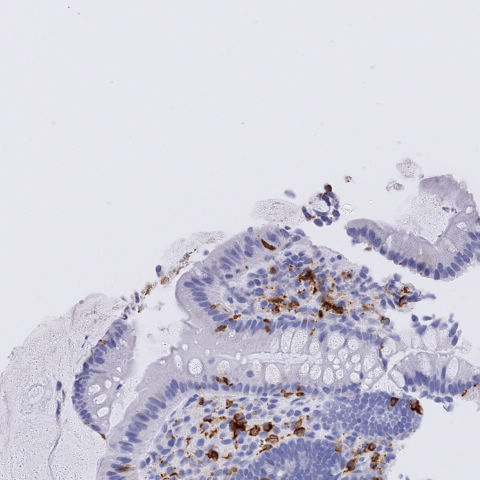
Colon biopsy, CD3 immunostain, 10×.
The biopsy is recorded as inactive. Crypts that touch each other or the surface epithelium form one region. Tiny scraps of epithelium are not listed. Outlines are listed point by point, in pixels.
Epithelium:
479,368 455,354 462,332 452,320 413,320 420,345 407,352 384,316 376,331 310,316 244,317 231,311 222,293 252,266 309,241 295,226 300,221 296,211 283,206 269,223 250,226 219,244 181,275 174,288 175,302 185,315 179,339 147,367 136,398 115,425 110,425 113,406 122,400 136,365 135,323 120,318 111,324 79,367 70,398 82,425 105,444 95,479 142,479 139,460 151,436 194,395 329,398 333,404 325,424 362,439 402,441 421,426 419,393 479,403
474,196 450,175 438,175 421,182 422,192 432,196 438,204 448,204 453,209 446,227 434,240 365,217 350,220 344,230 352,244 364,244 413,274 434,281 451,281 470,266 479,264 479,212
377,479 370,474 341,477 345,465 342,447 327,439 301,437 270,447 240,467 221,469 200,479
Epithelium makes up about 55% of the tissue, in 3 regions, 3 cut by the border.